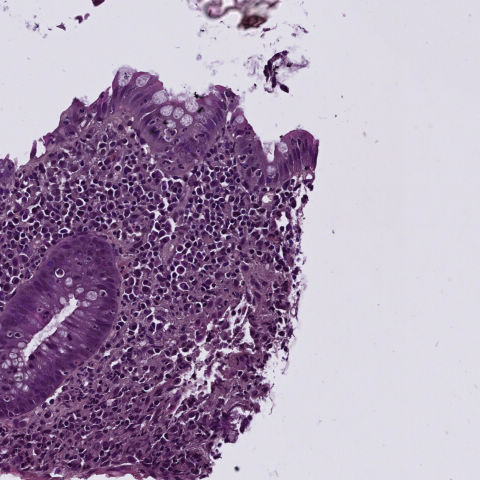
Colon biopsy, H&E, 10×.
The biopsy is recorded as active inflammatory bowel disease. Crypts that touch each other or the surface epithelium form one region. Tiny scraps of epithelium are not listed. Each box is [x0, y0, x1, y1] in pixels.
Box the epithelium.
[0, 235, 121, 422]
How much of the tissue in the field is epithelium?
About 15%.